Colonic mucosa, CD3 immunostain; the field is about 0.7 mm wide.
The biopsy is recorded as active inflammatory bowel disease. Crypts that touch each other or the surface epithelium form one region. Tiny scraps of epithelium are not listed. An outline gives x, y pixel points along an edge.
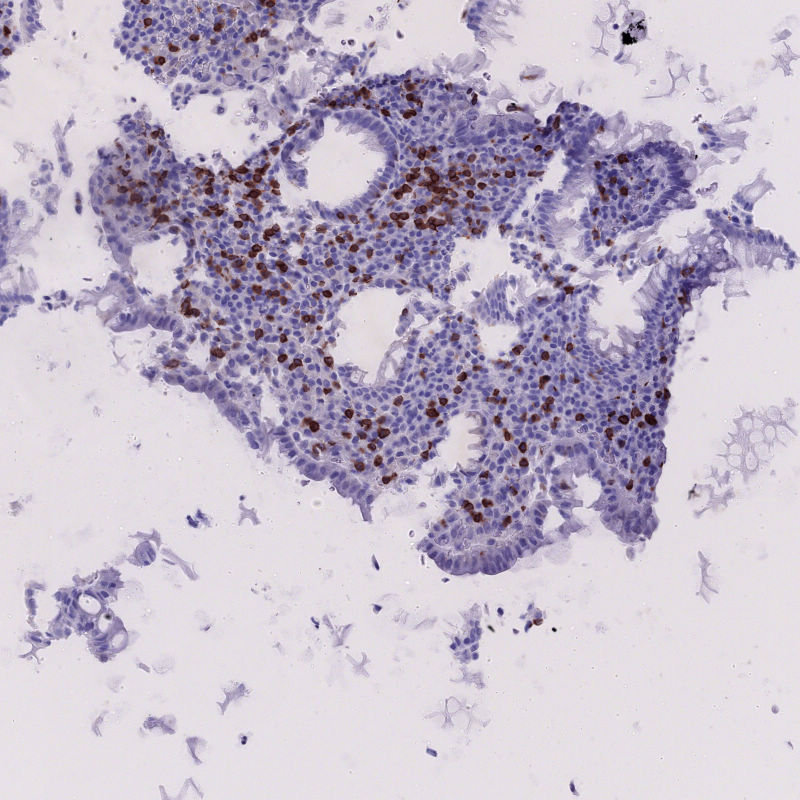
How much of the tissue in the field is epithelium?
About 25%.
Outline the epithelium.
(43, 0) (23, 0) (18, 22) (22, 41) (25, 44) (34, 42) (37, 35) (46, 28) (40, 18) (40, 12) (44, 6)
(376, 41) (367, 46) (363, 43) (362, 50) (355, 55) (334, 52) (325, 46) (322, 37) (297, 24) (284, 40) (271, 35) (251, 45) (234, 59) (232, 67) (246, 91) (254, 91) (246, 99) (247, 107) (256, 116) (286, 129) (292, 125) (292, 114) (299, 109) (300, 101) (334, 85) (349, 74) (356, 85) (367, 78) (369, 61) (377, 53); excluding (305, 51) (307, 64) (302, 66) (286, 82) (283, 83) (280, 80) (275, 80) (275, 90) (268, 99) (264, 87) (267, 86) (268, 83) (277, 74) (282, 75) (286, 71) (288, 64) (285, 62) (289, 57) (289, 53) (291, 52) (297, 54) (300, 50)
(322, 109) (304, 133) (285, 145) (279, 158) (288, 181) (299, 189) (306, 189) (309, 175) (307, 155) (323, 137) (327, 126) (331, 124) (337, 131) (360, 135) (361, 144) (382, 161) (365, 189) (333, 206) (319, 200) (307, 202) (313, 215) (330, 222) (346, 222) (356, 218) (382, 196) (396, 171) (399, 151) (385, 125) (363, 111)
(517, 0) (469, 0) (462, 19) (480, 49) (472, 56) (461, 54) (452, 61) (446, 60) (445, 66) (450, 73) (468, 77) (489, 65) (484, 50) (491, 48) (497, 40) (510, 39) (507, 19) (518, 13)
(453, 135) (461, 146) (479, 147) (507, 137) (531, 134) (541, 121) (530, 110) (487, 112) (472, 105) (460, 115)
(621, 113) (593, 116) (573, 133) (559, 186) (545, 189) (534, 210) (545, 248) (557, 255) (568, 240) (576, 239) (574, 254) (593, 262) (589, 273) (579, 272) (588, 280) (577, 310) (572, 355) (593, 379) (616, 377) (640, 364) (677, 281) (697, 279) (715, 287) (731, 272) (779, 265) (792, 270) (799, 260) (784, 238) (730, 222) (712, 209) (704, 213) (707, 225) (690, 233) (681, 250) (656, 239) (672, 213) (696, 206) (695, 155) (670, 138) (668, 126) (633, 126); excluding (647, 267) (648, 273) (634, 298) (637, 305) (636, 313) (642, 321) (642, 326) (634, 329) (619, 325) (616, 328) (616, 337) (613, 338) (610, 330) (602, 326) (591, 313) (592, 307) (600, 304) (602, 289) (590, 281) (595, 281) (609, 271) (597, 269) (603, 265) (616, 267) (616, 275) (621, 283) (631, 279) (637, 270); excluding (656, 162) (665, 176) (666, 189) (647, 213) (617, 233) (610, 247) (602, 243) (596, 247) (590, 210) (601, 187) (598, 163)
(698, 125) (698, 130) (704, 139) (701, 144) (701, 148) (704, 151) (721, 151) (725, 148) (736, 148) (744, 141) (742, 136) (736, 131) (723, 130) (717, 124) (702, 121)
(0, 189) (0, 306) (30, 304) (38, 282) (19, 258) (33, 251) (31, 242) (40, 224) (29, 225) (32, 214) (28, 204) (19, 198) (10, 201)
(767, 181) (758, 178) (742, 187) (733, 196) (734, 201) (745, 210) (751, 211) (756, 203) (771, 189) (772, 186)
(85, 291) (82, 304) (92, 307) (102, 326) (110, 331) (124, 333) (151, 328) (171, 335) (169, 341) (163, 341) (156, 348) (154, 362) (141, 367) (140, 373) (149, 383) (162, 382) (204, 395) (225, 421) (243, 435) (248, 447) (259, 457) (269, 459) (275, 448) (285, 464) (299, 475) (315, 483) (326, 483) (331, 491) (356, 507) (365, 522) (373, 520) (374, 504) (382, 493) (382, 485) (362, 482) (336, 464) (319, 462) (303, 454) (284, 427) (262, 417) (256, 410) (239, 405) (217, 381) (202, 375) (186, 355) (191, 341) (186, 326) (164, 300) (159, 298) (148, 302) (131, 277) (115, 270) (102, 285)
(454, 306) (451, 303) (425, 303) (411, 295) (398, 318) (395, 339) (389, 345) (376, 372) (370, 375) (359, 366) (345, 362) (337, 368) (344, 385) (356, 398) (365, 402) (381, 405) (390, 401) (401, 391) (415, 360) (422, 331) (434, 321) (436, 316) (451, 312)
(464, 306) (472, 318) (488, 327) (510, 325) (522, 329) (532, 323) (554, 297) (538, 296) (536, 292) (526, 296) (525, 289) (529, 286) (527, 277) (523, 274) (507, 274) (497, 277) (484, 290) (475, 292)
(659, 521) (652, 507) (635, 503) (619, 487) (588, 445) (564, 439) (549, 448) (543, 461) (543, 469) (549, 479) (549, 494) (531, 506) (522, 529) (514, 537) (494, 545) (474, 544) (452, 553) (435, 545) (425, 535) (418, 548) (438, 568) (456, 577) (494, 576) (511, 571) (540, 551) (558, 543) (571, 543) (575, 536) (589, 529) (575, 511) (585, 506) (578, 493) (577, 482) (583, 477) (599, 488) (598, 496) (588, 507) (622, 542) (636, 543) (649, 538)
(482, 411) (469, 410) (465, 414) (465, 417) (471, 422) (468, 430) (471, 441) (467, 446) (469, 456) (464, 462) (459, 462) (451, 470) (436, 470) (433, 472) (429, 483) (432, 489) (442, 489) (448, 484) (462, 489) (472, 481) (488, 457) (488, 450) (494, 436) (488, 418)
(121, 572) (106, 563) (87, 576) (75, 574) (69, 586) (57, 590) (57, 613) (45, 632) (34, 629) (24, 636) (31, 646) (26, 658) (36, 657) (39, 650) (73, 633) (86, 636) (89, 648) (102, 663) (122, 653) (130, 643) (130, 633) (112, 607) (125, 586)
(35, 582) (29, 582) (25, 588) (25, 605) (28, 609) (29, 615) (27, 621) (31, 626) (34, 624) (34, 619) (37, 613) (35, 593) (43, 588) (42, 585)
(155, 531) (150, 535) (141, 534) (139, 532) (137, 533) (136, 536) (142, 537) (144, 540) (139, 543) (133, 553) (127, 559) (131, 563) (140, 566) (148, 566) (155, 560) (156, 552) (149, 542) (151, 539) (154, 540) (158, 545) (160, 540)